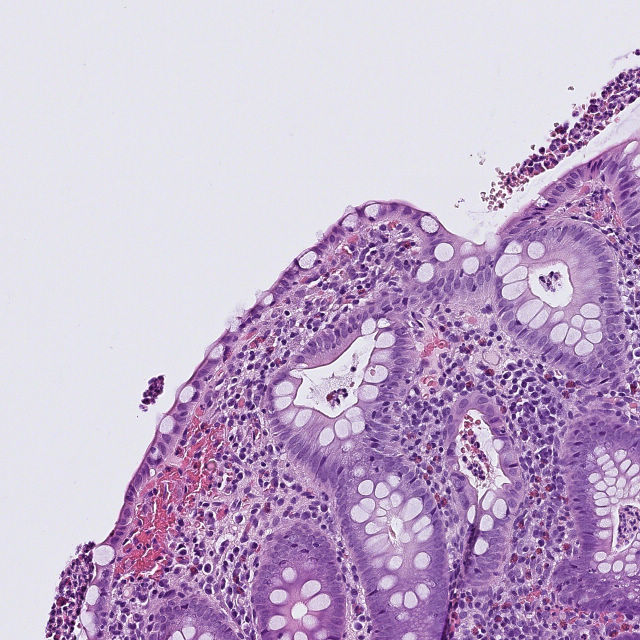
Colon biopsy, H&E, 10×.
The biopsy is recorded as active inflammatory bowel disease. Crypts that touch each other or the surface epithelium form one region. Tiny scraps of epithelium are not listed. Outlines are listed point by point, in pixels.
Epithelium makes up about 45% of the tissue, in 6 regions, 5 cut by the border.
Epithelium:
(639, 133) (553, 181) (496, 233) (492, 247) (454, 235) (436, 216) (395, 200) (356, 206) (300, 255) (252, 308) (224, 330) (208, 349) (208, 367) (195, 370) (177, 391) (169, 410) (159, 418) (154, 437) (125, 492) (114, 527) (103, 543) (112, 551) (112, 557) (96, 567) (90, 581) (97, 596) (86, 606) (90, 618) (84, 628) (86, 639) (108, 639) (112, 569) (131, 527) (136, 504) (146, 484) (170, 457) (194, 406) (215, 370) (229, 357) (241, 332) (278, 305) (299, 282) (307, 284) (314, 280) (316, 269) (330, 250) (352, 241) (371, 225) (384, 220) (406, 223) (419, 237) (420, 253) (408, 268) (404, 286) (412, 305) (446, 305) (488, 297) (507, 333) (529, 352) (581, 381) (618, 383) (626, 368) (626, 335) (613, 254) (601, 235) (587, 224) (553, 220) (552, 215) (587, 183) (604, 183) (612, 190) (626, 231) (639, 242); excluding (506, 278) (517, 268) (529, 270) (557, 263) (565, 265) (572, 286) (580, 296) (579, 303) (598, 309) (595, 319) (600, 324) (600, 340) (592, 345) (589, 352) (579, 352) (576, 344) (554, 339) (554, 331) (560, 324) (549, 317) (534, 326) (531, 320) (523, 320) (520, 312) (536, 296) (528, 288) (514, 298) (507, 297)
(388, 295) (306, 344) (265, 388) (263, 417) (289, 460) (335, 501) (370, 639) (453, 639) (443, 519) (398, 452) (397, 416) (417, 351) (399, 298); excluding (373, 322) (372, 333) (377, 338) (391, 336) (392, 342) (387, 346) (376, 347) (365, 368) (372, 374) (377, 369) (384, 369) (386, 374) (380, 381) (365, 380) (359, 386) (357, 400) (353, 406) (359, 411) (359, 417) (363, 421) (362, 429) (345, 436) (336, 433) (330, 442) (323, 444) (322, 433) (326, 429) (334, 428) (337, 420) (315, 408) (294, 402) (303, 379) (294, 373) (333, 363) (364, 335) (365, 325)
(483, 395) (456, 407) (445, 455) (466, 531) (463, 576) (477, 586) (497, 574) (525, 486) (504, 417); excluding (472, 412) (476, 412) (488, 428) (498, 466) (507, 479) (498, 488) (489, 488) (482, 493) (462, 471) (457, 454) (458, 430)
(597, 413) (574, 423) (565, 441) (577, 545) (553, 582) (561, 601) (579, 611) (639, 616) (639, 528) (625, 549) (615, 550) (610, 490) (623, 481) (626, 498) (639, 504) (639, 430)
(148, 639) (240, 639) (218, 608) (202, 597) (171, 601) (155, 615)
(279, 531) (266, 546) (252, 587) (261, 639) (341, 639) (347, 598) (330, 542) (304, 524)